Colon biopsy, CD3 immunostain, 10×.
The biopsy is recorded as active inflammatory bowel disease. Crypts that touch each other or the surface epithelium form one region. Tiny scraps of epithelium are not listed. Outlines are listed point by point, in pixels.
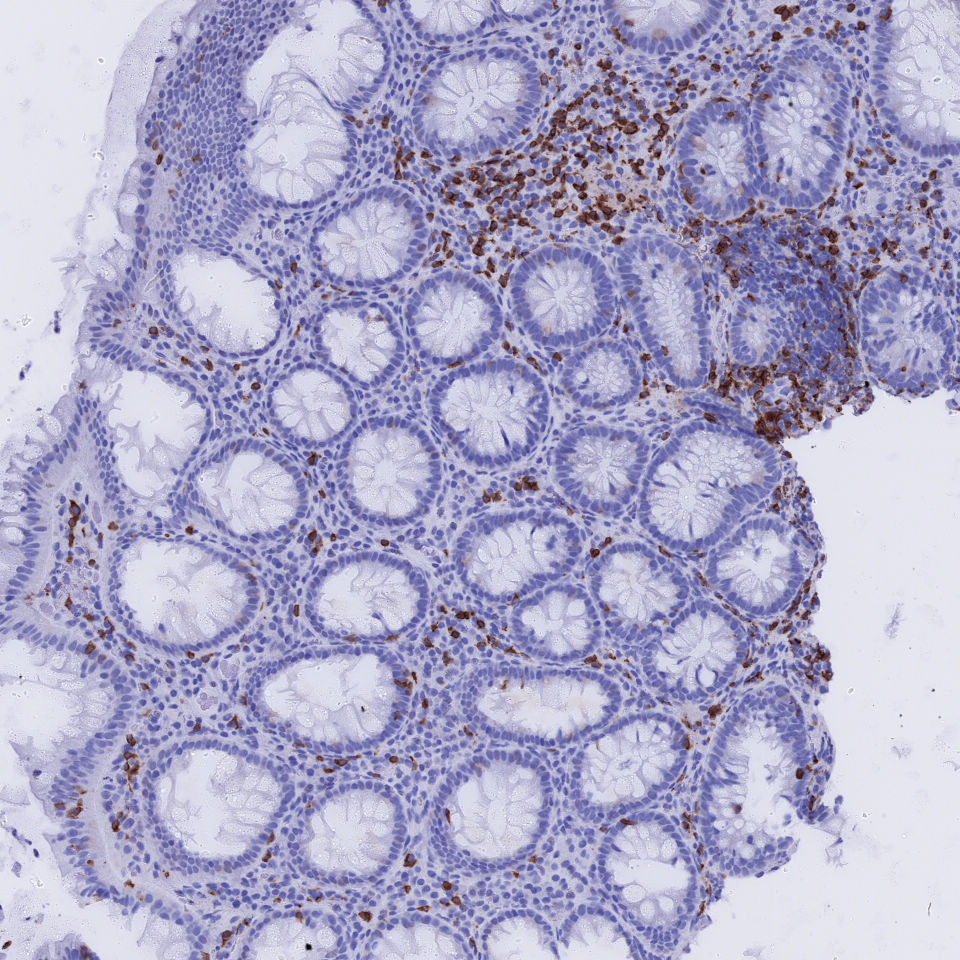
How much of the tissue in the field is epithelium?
About 60%.
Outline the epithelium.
370,0 195,0 154,44 133,121 136,155 112,206 124,239 96,253 85,287 77,366 38,421 40,435 5,449 0,650 23,642 34,666 60,678 54,689 75,709 70,729 49,749 31,738 10,745 56,827 42,836 81,909 107,905 129,931 140,913 137,944 153,947 157,959 211,959 214,938 163,891 119,879 99,818 115,801 106,777 137,714 137,693 115,658 56,626 38,606 53,504 67,481 87,484 102,530 109,611 151,652 173,659 208,653 255,618 261,593 253,570 191,531 252,544 287,536 307,513 306,480 259,439 230,440 204,455 212,407 185,374 136,345 128,322 140,307 160,309 206,351 231,360 260,357 279,343 288,321 281,291 239,247 265,214 317,207 353,177 362,118 393,67 390,38; excluding 127,564 140,559 143,546 149,543 157,547 166,545 166,553 173,551 178,554 186,549 187,556 193,558 184,562 182,575 169,570 162,579 174,581 172,590 181,587 189,592 194,578 204,569 212,567 214,575 222,577 227,574 231,578 225,605 218,613 210,614 204,624 200,624 187,600 171,598 151,628 146,628 137,617 138,611 123,597; excluding 238,457 252,455 258,459 257,465 250,472 251,475 268,473 283,481 281,486 283,494 275,501 282,507 281,510 286,512 285,514 277,514 272,518 262,516 259,524 249,523 245,508 236,509 224,506 224,500 230,496 224,488 232,465; excluding 116,447 118,447 125,453 128,453 133,448 137,449 138,461 135,465 135,470 137,472 143,472 145,474 148,474 149,477 153,480 152,484 148,483 145,486 146,487 145,490 149,490 151,492 150,494 141,493 128,484 120,468 119,455 115,450; excluding 125,372 138,372 144,378 156,376 178,396 186,394 182,408 191,405 198,407 200,412 186,429 192,431 179,446 156,435 150,447 142,438 138,422 132,425 110,423 110,412 118,408 115,402 121,398 123,386 119,380; excluding 177,271 186,266 185,261 192,257 201,264 232,261 250,276 249,282 261,281 265,284 262,294 271,300 266,324 270,331 259,341 254,341 247,331 240,338 234,338 229,330 220,325 219,307 214,306 208,313 202,312 187,287 178,287; excluding 321,128 324,131 324,134 320,138 315,138 305,144 306,154 300,162 300,168 298,170 292,170 286,167 284,157 282,156 278,160 272,161 260,150 260,148 269,140 272,139 276,141 279,137 279,132 292,123 298,127 309,125; excluding 352,6 357,19 337,36 337,50 343,55 332,66 329,78 321,78 301,64 290,64 274,74 269,85 254,96 248,88 253,67 286,31 293,29 299,40 315,31 314,16 310,13 313,6 320,7 323,1 346,2
414,36 439,46 463,44 506,26 535,25 564,0 397,0
535,59 513,47 492,46 434,64 420,80 409,111 419,144 453,164 511,149 530,132 543,106 545,76
611,32 629,49 672,56 695,47 729,0 603,0
829,52 814,43 788,50 751,118 724,98 690,114 676,158 687,203 727,219 763,203 808,208 824,202 842,167 850,80
881,0 869,36 869,89 889,133 912,154 930,161 959,159 959,134 948,130 946,103 927,95 921,78 902,70 905,64 918,64 919,50 913,49 924,45 959,88 959,0
412,196 377,186 324,216 308,241 313,267 347,288 374,289 404,279 428,248 424,211
527,257 510,281 513,312 536,343 578,348 560,371 567,396 591,411 632,402 642,371 623,344 600,337 619,307 607,266 576,246 546,246
626,240 617,253 616,276 643,341 669,380 683,389 701,387 714,355 702,266 661,236
324,304 311,319 317,360 300,362 272,382 265,402 269,421 299,447 341,444 334,477 357,520 380,529 407,526 432,508 443,478 440,453 425,430 399,415 359,423 354,386 380,387 394,376 404,359 403,336 380,303; excluding 390,462 396,467 394,482 391,485 383,484 380,487 382,490 388,492 388,499 381,508 373,508 362,498 365,487 361,484 359,471 365,468 374,472 382,463; excluding 315,374 320,377 320,383 325,387 325,390 322,392 314,392 312,399 309,401 306,395 297,388 295,381 299,376; excluding 335,317 338,318 348,317 354,320 360,326 355,341 344,354 339,355 335,353 333,347 334,343 338,343 340,341 339,334 340,329 333,322 333,319
449,269 423,280 405,309 420,357 453,368 431,390 428,410 466,463 505,469 537,447 549,423 550,398 527,366 501,357 476,361 499,341 502,309 484,282; excluding 472,384 480,391 480,410 476,411 471,406 463,416 458,412 459,405 452,400 451,394 459,385 464,386
762,289 753,289 742,298 730,318 729,347 743,366 771,361 788,336 780,301
908,265 864,294 859,324 870,370 892,391 915,397 930,392 949,372 955,337 938,286 929,274
454,541 451,561 463,586 488,603 511,604 512,638 537,659 583,659 599,645 604,623 637,648 661,699 690,705 721,690 748,655 742,624 713,602 693,600 681,570 639,542 615,545 591,563 588,594 561,580 573,574 583,541 557,513 488,513
782,468 769,439 707,421 682,426 647,471 644,436 606,424 569,432 553,450 552,464 564,495 602,516 622,511 641,488 643,527 682,552 708,548 771,492
424,568 376,550 328,560 306,588 303,611 333,644 256,665 241,696 253,719 315,754 351,754 395,734 409,711 413,683 385,645 425,617 430,588; excluding 282,675 286,678 287,684 278,691 279,693 292,694 296,702 296,706 288,715 276,711 267,702 265,695 267,687 276,682; excluding 374,658 379,672 376,681 379,692 362,705 350,702 336,709 329,709 322,718 311,708 305,711 299,709 307,701 294,685 301,666 346,663 349,669 353,669 366,657; excluding 353,569 357,580 364,577 370,580 379,578 381,586 394,589 390,594 372,595 368,601 371,620 365,629 352,621 332,622 321,607 325,585 334,577
761,517 745,523 715,551 706,575 708,586 731,603 768,618 797,594 811,539 777,519; excluding 775,539 785,549 785,551 772,560 769,576 766,579 761,579 751,569 742,564 741,561 745,556 749,556 757,562 763,555 769,555 771,552 770,549 767,548 764,544 771,539
287,769 216,737 175,742 151,758 141,794 160,874 206,880 253,866 295,797; excluding 193,752 222,753 222,758 231,762 231,771 220,779 213,777 210,783 219,797 244,797 240,806 227,807 228,821 234,828 228,830 223,826 215,836 232,849 236,847 236,852 208,854 187,847 190,841 194,842 194,834 178,826 175,810 181,805 176,798 178,775 187,771 193,762
525,752 475,754 438,785 424,829 428,854 443,867 468,877 491,875 537,849 552,818 554,788 546,767; excluding 461,789 465,785 473,783 477,788 480,804 488,810 491,805 491,781 509,796 519,792 521,795 517,802 524,820 520,826 520,831 501,832 500,834 490,832 487,822 483,820 479,825 480,832 468,832 465,816 459,803
475,668 457,696 464,721 504,742 578,747 570,762 568,797 583,821 607,828 596,855 599,878 654,950 676,949 698,909 699,875 675,825 644,807 687,763 690,743 683,726 658,712 631,714 612,724 621,691 595,671 504,663; excluding 649,840 657,847 657,862 673,868 680,865 686,874 685,884 681,888 648,893 641,899 630,899 626,894 627,890 631,887 638,887 639,883 637,881 619,882 616,879 615,866 617,864 627,866 632,860 638,859 636,853 625,849 626,845 633,845 636,841 643,844; excluding 609,741 615,745 620,756 626,748 632,752 654,750 657,762 654,765 655,775 653,777 647,775 643,765 640,765 634,773 642,785 641,793 631,791 618,794 614,800 607,798 607,767 614,760 607,752 607,743; excluding 602,699 596,714 592,715 584,709 579,721 571,718 567,728 559,727 553,733 532,729 511,717 521,705 511,700 515,689 530,690 544,700 554,688 576,689 583,693 586,688 592,687
780,684 747,694 732,708 716,732 706,760 697,806 699,832 712,864 729,878 748,878 770,867 783,866 797,849 793,835 770,833 764,823 752,827 745,817 750,757 743,744 756,733 762,733 762,740 779,750 778,763 769,767 766,780 781,781 773,800 788,805 782,826 790,827 799,821 838,836 846,824 840,805 826,804 826,790 812,784 814,758 807,719 792,691
390,787 372,780 344,782 311,802 283,835 299,872 336,887 369,885 390,874 408,839 403,804; excluding 356,804 360,820 372,827 366,834 357,859 353,860 344,855 336,865 319,862 311,848 319,836 315,829 316,824 326,823 325,811 329,807 347,808 351,804
101,958 87,943 84,942 78,936 71,934 55,940 46,941 35,950 30,959 101,959
351,957 336,917 319,908 277,910 262,918 242,939 235,959 257,959 273,937 285,947 302,939 302,959
361,957 405,959 409,955 419,955 422,948 417,934 429,931 433,935 435,955 439,959 475,959 462,935 440,920 419,912 405,913 380,922 368,936
642,944 619,917 595,902 579,905 556,928 543,915 532,909 507,909 493,917 484,926 480,935 480,959 510,959 496,953 493,946 509,933 508,926 516,929 519,922 527,930 536,933 537,944 542,950 550,953 553,959 561,959 565,954 560,951 561,946 568,949 572,940 586,945 586,933 600,938 606,930 608,931 607,938 611,943 623,940 627,947 627,959 644,959